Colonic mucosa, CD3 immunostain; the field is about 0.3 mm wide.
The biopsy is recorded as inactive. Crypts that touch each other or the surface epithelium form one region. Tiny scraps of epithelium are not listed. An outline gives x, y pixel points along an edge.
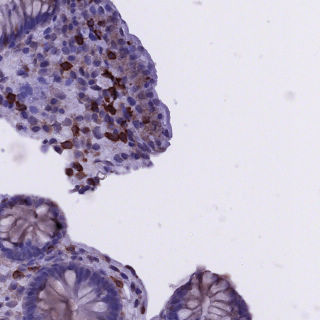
Epithelium:
0,51 56,18 61,0 0,0
17,195 0,204 0,258 10,262 32,261 50,251 64,236 65,218 56,203 47,198
24,299 26,319 123,318 118,285 101,271 75,262 40,270
166,308 166,319 252,319 232,282 207,270 200,270 173,292
Epithelium makes up about 30% of the tissue, in 4 regions, 4 cut by the border.